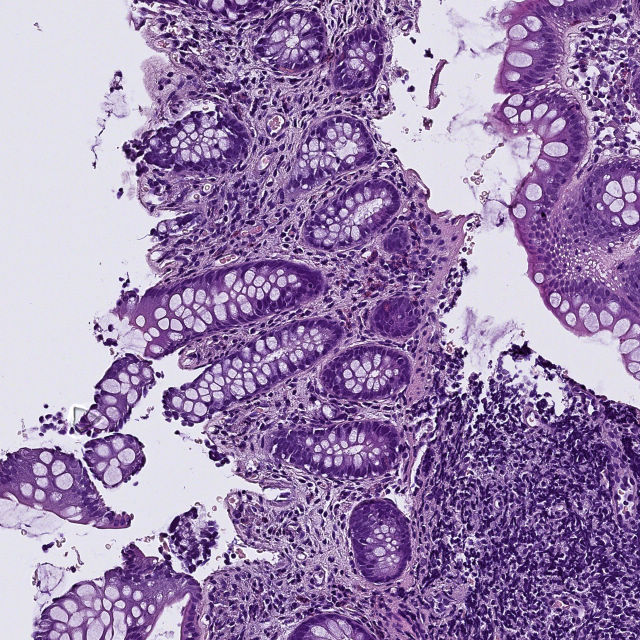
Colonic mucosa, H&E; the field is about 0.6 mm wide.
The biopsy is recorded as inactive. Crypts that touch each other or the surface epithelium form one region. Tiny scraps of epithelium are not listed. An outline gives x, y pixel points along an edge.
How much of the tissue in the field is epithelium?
About 35%.
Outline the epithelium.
(250, 138) (232, 115) (197, 111) (156, 134) (145, 131) (125, 141) (121, 150) (133, 162) (142, 158) (179, 175) (216, 176) (248, 154)
(133, 0) (149, 5) (189, 6) (220, 18) (255, 15) (269, 0)
(281, 10) (266, 27) (255, 48) (256, 54) (271, 67) (294, 74) (319, 65) (325, 59) (329, 39) (320, 17) (305, 9)
(364, 124) (351, 116) (338, 115) (312, 126) (287, 165) (285, 191) (295, 198) (326, 180) (370, 164) (377, 153)
(379, 27) (362, 27) (344, 39) (332, 74) (332, 82) (337, 88) (357, 92) (377, 82) (386, 51) (386, 33)
(515, 2) (499, 16) (507, 47) (496, 77) (496, 90) (504, 99) (493, 120) (511, 137) (534, 136) (540, 142) (531, 170) (509, 206) (527, 253) (527, 273) (546, 307) (568, 331) (590, 337) (626, 323) (619, 338) (636, 346) (623, 360) (639, 379) (639, 250) (614, 271) (612, 287) (571, 274) (563, 263) (574, 250) (639, 233) (639, 160) (603, 163) (561, 208) (563, 191) (589, 142) (585, 114) (558, 77) (565, 32) (604, 15) (622, 0)
(398, 191) (382, 179) (358, 182) (313, 214) (303, 229) (305, 242) (327, 252) (368, 243) (398, 212) (402, 201)
(405, 231) (398, 230) (388, 234) (381, 241) (381, 248) (383, 251) (389, 255) (394, 255) (406, 250) (410, 246) (411, 240) (410, 236)
(321, 273) (284, 259) (255, 260) (142, 294) (128, 291) (115, 311) (142, 334) (145, 347) (141, 354) (118, 359) (96, 386) (94, 402) (80, 420) (83, 431) (94, 436) (85, 446) (85, 462) (58, 448) (15, 452) (0, 463) (0, 499) (16, 499) (101, 530) (128, 527) (129, 516) (114, 512) (94, 481) (117, 487) (145, 463) (138, 438) (120, 430) (155, 382) (153, 362) (215, 333) (316, 299) (325, 286)
(343, 329) (327, 318) (307, 318) (263, 332) (213, 359) (194, 380) (167, 390) (165, 412) (195, 424) (250, 401) (323, 360) (339, 345)
(411, 361) (396, 349) (374, 344) (358, 345) (345, 350) (322, 372) (321, 381) (328, 391) (339, 398) (357, 402) (380, 401) (410, 382)
(388, 298) (374, 311) (371, 318) (372, 327) (381, 335) (396, 340) (409, 337) (421, 322) (420, 309) (406, 297)
(217, 523) (209, 520) (196, 533) (194, 506) (172, 520) (170, 551) (182, 572) (129, 546) (119, 566) (75, 583) (43, 611) (38, 639) (114, 639) (119, 629) (123, 639) (147, 639) (164, 610) (182, 600) (179, 639) (203, 639) (204, 594) (193, 574) (217, 546)
(401, 440) (388, 422) (365, 419) (315, 429) (281, 427) (266, 437) (266, 450) (299, 469) (360, 479) (390, 471) (399, 459)
(369, 499) (351, 514) (349, 537) (363, 577) (383, 586) (403, 575) (411, 561) (412, 536) (407, 519) (393, 501)
(288, 639) (378, 639) (358, 620) (336, 611) (309, 618)